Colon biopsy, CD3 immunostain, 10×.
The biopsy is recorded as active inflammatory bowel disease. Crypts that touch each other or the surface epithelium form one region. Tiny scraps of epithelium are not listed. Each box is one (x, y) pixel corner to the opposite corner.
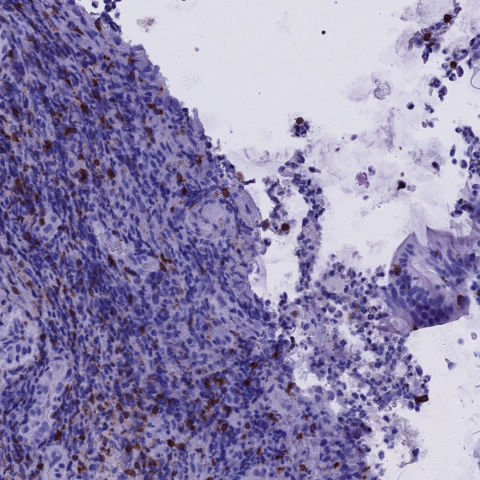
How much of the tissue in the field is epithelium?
About 5%.
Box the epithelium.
(378, 181) to (479, 335)